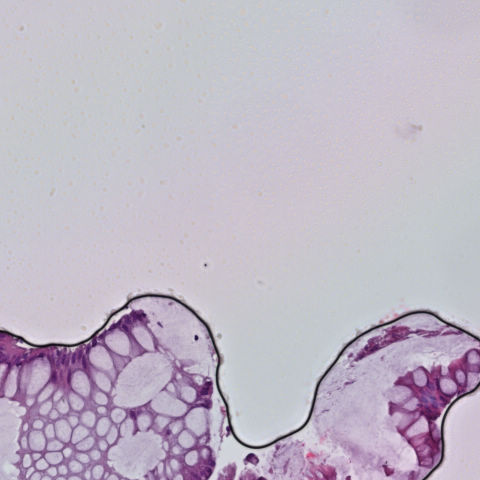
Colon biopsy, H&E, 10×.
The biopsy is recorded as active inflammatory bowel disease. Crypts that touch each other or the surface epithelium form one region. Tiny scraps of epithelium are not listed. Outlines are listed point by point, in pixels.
Epithelium:
(213, 384) (174, 364) (161, 390) (180, 413) (151, 401) (117, 403) (120, 375) (149, 351) (140, 334) (160, 345) (142, 311) (75, 348) (23, 348) (0, 329) (0, 399) (15, 404) (15, 479) (210, 479); excluding (126, 426) (130, 427) (130, 432) (135, 436) (152, 434) (161, 441) (163, 456) (140, 478) (130, 478) (119, 473) (111, 465) (111, 451) (124, 438)
(479, 343) (447, 365) (418, 366) (393, 385) (388, 413) (397, 420) (397, 431) (424, 472) (434, 468) (442, 449) (438, 429) (442, 411) (479, 386)
(337, 473) (333, 466) (324, 464) (324, 459) (318, 465) (309, 460) (309, 467) (307, 469) (308, 472) (303, 472) (302, 474) (308, 479) (336, 479)
Epithelium makes up about 15% of the tissue, in 3 regions, 3 cut by the border.